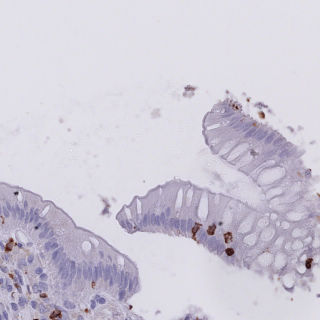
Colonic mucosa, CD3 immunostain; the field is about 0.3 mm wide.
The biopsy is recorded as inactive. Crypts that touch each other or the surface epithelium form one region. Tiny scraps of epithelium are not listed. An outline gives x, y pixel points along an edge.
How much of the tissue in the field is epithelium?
About 70%.
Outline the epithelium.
220,100 203,117 203,140 257,189 257,200 171,179 135,196 115,220 128,235 191,239 228,265 267,275 292,292 311,277 319,257 311,173 281,132 233,100
0,181 0,263 4,240 20,235 37,250 64,296 104,294 125,305 142,290 139,266 52,200